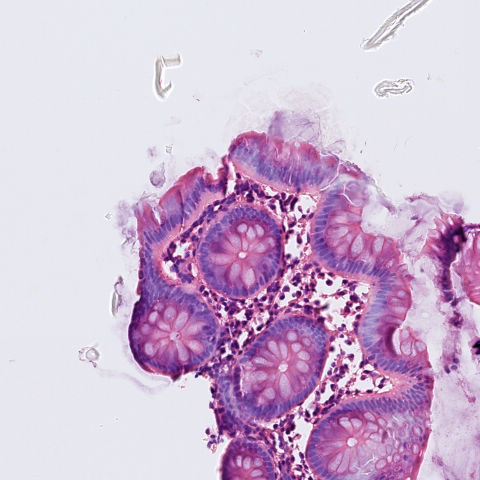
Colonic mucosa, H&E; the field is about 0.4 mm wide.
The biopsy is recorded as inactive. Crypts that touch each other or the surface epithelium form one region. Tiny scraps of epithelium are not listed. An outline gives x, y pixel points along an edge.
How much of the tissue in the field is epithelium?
About 55%.
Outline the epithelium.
(135, 208) (138, 299) (129, 344) (142, 367) (177, 379) (213, 355) (221, 327) (195, 293) (165, 272) (166, 244) (228, 189) (234, 172) (316, 196) (308, 235) (312, 253) (329, 271) (368, 285) (367, 304) (354, 330) (367, 362) (397, 383) (335, 409) (313, 429) (305, 457) (320, 479) (416, 479) (431, 433) (435, 375) (427, 347) (404, 325) (414, 277) (401, 246) (364, 229) (370, 178) (359, 167) (304, 141) (289, 141) (279, 129) (249, 132) (232, 142) (216, 178) (206, 167) (195, 167) (164, 195)
(263, 207) (235, 207) (209, 229) (198, 248) (199, 273) (210, 288) (228, 298) (257, 295) (286, 270) (284, 229)
(448, 214) (435, 223) (421, 254) (433, 268) (429, 277) (439, 300) (457, 312) (465, 298) (479, 305) (479, 224)
(321, 318) (286, 315) (271, 323) (248, 347) (228, 379) (244, 417) (263, 423) (278, 419) (315, 390) (332, 338)
(222, 458) (221, 479) (278, 479) (275, 462) (256, 443) (237, 440) (228, 447)